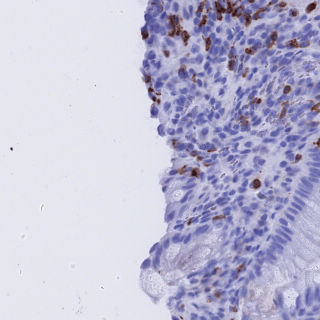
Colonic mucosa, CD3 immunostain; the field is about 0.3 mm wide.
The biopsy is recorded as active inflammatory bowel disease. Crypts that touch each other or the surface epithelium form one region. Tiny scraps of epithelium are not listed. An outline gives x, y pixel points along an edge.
Epithelium makes up about 30% of the tissue, in 3 regions, 1 cut by the border.
Epithelium:
234,219 216,213 194,227 166,235 151,248 140,264 139,280 144,293 154,304 164,296 162,291 154,292 150,287 154,277 159,277 169,289 196,286 233,261 240,253
187,162 174,164 161,181 161,189 165,196 163,217 170,224 186,216 201,188 203,180 201,171
319,138 235,294 240,319 319,319